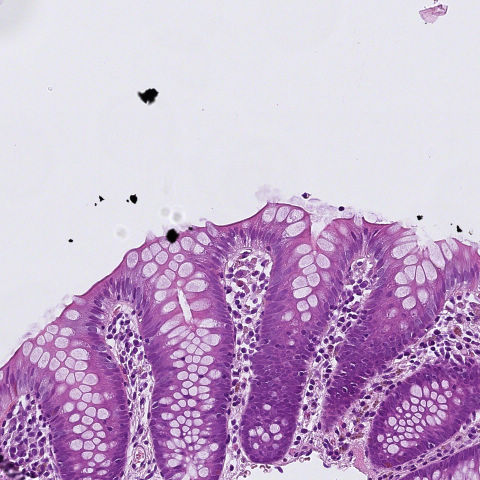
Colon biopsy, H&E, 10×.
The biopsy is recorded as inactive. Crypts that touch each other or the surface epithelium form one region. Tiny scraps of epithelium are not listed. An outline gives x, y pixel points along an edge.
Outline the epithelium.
479,253 441,240 440,265 418,247 398,256 409,240 405,228 354,216 334,219 315,236 306,207 276,202 228,225 168,233 129,251 0,369 0,422 21,398 35,399 62,479 122,479 133,416 106,330 110,315 129,307 154,376 149,429 161,475 220,479 236,354 222,276 237,252 255,250 272,266 240,440 253,462 275,463 293,440 311,361 351,265 366,259 374,284 338,350 322,406 327,431 426,333 449,296 479,292
479,363 428,365 400,383 373,421 367,440 372,463 391,469 451,439 479,412
479,443 398,479 479,479
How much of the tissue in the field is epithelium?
About 70%.